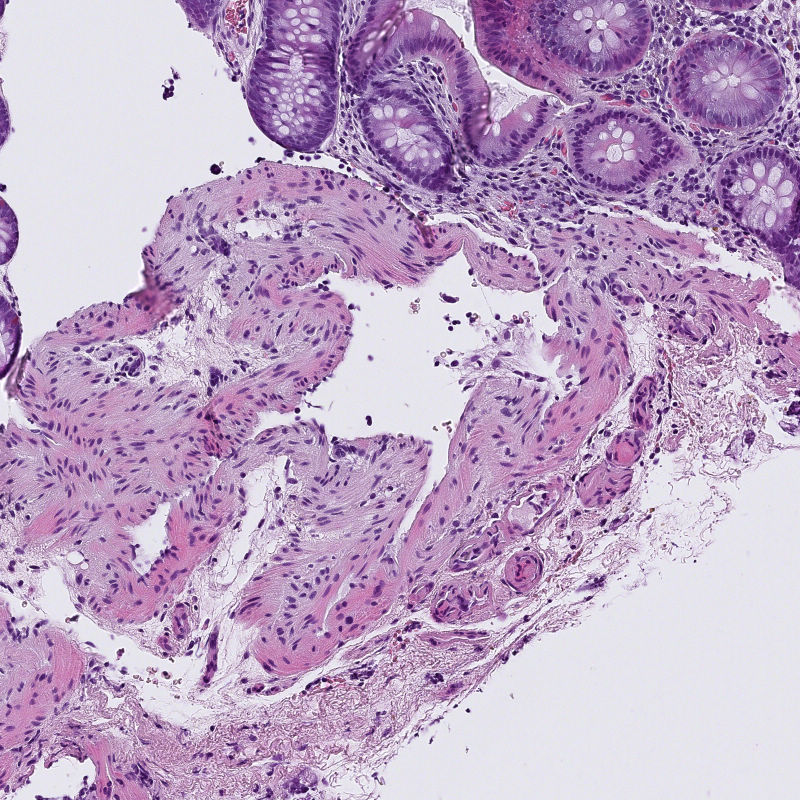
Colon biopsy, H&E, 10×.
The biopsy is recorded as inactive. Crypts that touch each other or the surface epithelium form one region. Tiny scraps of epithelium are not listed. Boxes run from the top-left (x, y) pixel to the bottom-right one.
Epithelium makes up about 15% of the tissue, in 10 regions, 8 cut by the border.
Epithelium:
(0, 94) to (11, 148)
(178, 0) to (224, 29)
(246, 0) to (345, 154)
(346, 0) to (653, 193)
(567, 107) to (689, 197)
(672, 33) to (787, 132)
(688, 0) to (764, 11)
(0, 196) to (20, 266)
(716, 146) to (799, 291)
(0, 294) to (23, 380)